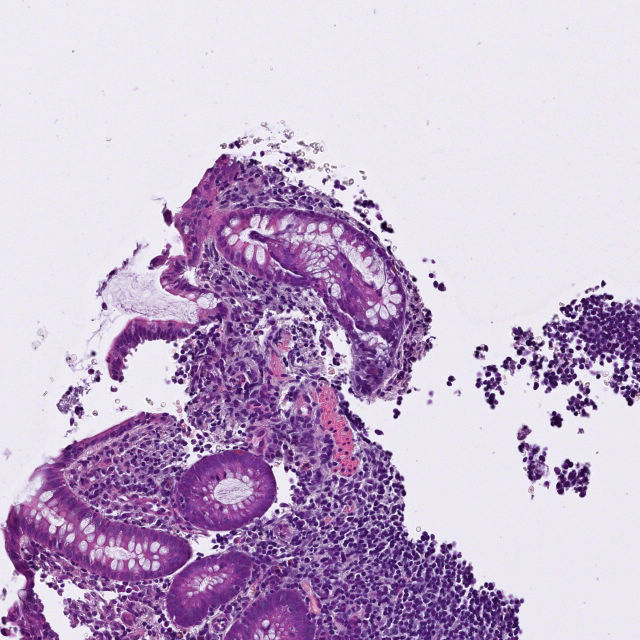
Colonic mucosa, H&E; the field is about 0.6 mm wide.
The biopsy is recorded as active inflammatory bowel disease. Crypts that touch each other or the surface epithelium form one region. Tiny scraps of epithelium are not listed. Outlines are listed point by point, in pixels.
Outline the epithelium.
(215, 165) (176, 217) (175, 229) (183, 252) (170, 256) (168, 243) (148, 267) (165, 266) (160, 277) (163, 288) (193, 304) (195, 315) (185, 319) (131, 320) (106, 360) (110, 376) (120, 382) (123, 379) (125, 357) (132, 355) (130, 349) (136, 351) (139, 343) (181, 340) (227, 317) (229, 309) (220, 295) (191, 283) (185, 275) (197, 265) (203, 242) (212, 230) (228, 261) (271, 282) (310, 289) (324, 302) (350, 340) (353, 361) (349, 377) (353, 388) (363, 396) (371, 395) (394, 369) (407, 317) (408, 299) (393, 259) (337, 215) (285, 206) (215, 213) (216, 189) (230, 171) (220, 163)
(119, 425) (97, 436) (74, 441) (38, 467) (30, 480) (39, 478) (40, 486) (28, 501) (10, 511) (4, 530) (5, 547) (25, 584) (19, 601) (1, 622) (11, 624) (20, 639) (60, 639) (46, 619) (44, 605) (34, 590) (34, 573) (25, 561) (30, 541) (105, 578) (121, 582) (164, 577) (181, 567) (191, 555) (189, 545) (177, 536) (110, 521) (82, 502) (66, 484) (66, 470) (97, 443) (121, 432)
(270, 466) (240, 450) (207, 456) (179, 481) (175, 506) (200, 529) (240, 529) (263, 516) (276, 499) (278, 487)
(248, 556) (240, 552) (219, 553) (191, 563) (174, 579) (169, 590) (167, 612) (172, 620) (183, 628) (195, 626) (233, 599) (250, 576) (252, 563)
(315, 626) (301, 597) (292, 590) (280, 590) (255, 602) (225, 639) (313, 639)
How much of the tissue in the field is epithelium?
About 30%.